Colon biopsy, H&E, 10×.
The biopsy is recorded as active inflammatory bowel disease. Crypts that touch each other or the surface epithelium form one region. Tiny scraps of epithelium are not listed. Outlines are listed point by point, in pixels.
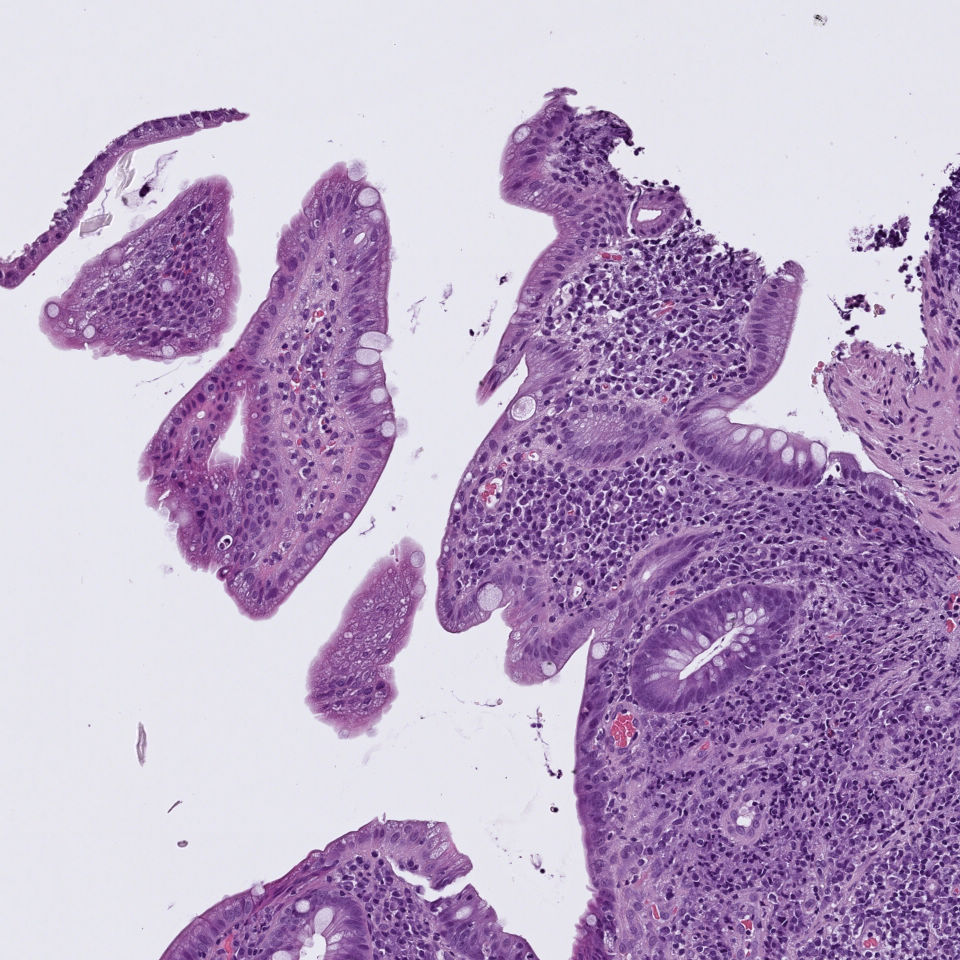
Epithelium:
(237, 112) (233, 109) (219, 108) (146, 121) (118, 138) (84, 171) (69, 193) (65, 207) (54, 214) (49, 228) (34, 242) (26, 245) (19, 256) (11, 259) (0, 258) (0, 285) (10, 289) (22, 283) (66, 240) (79, 224) (88, 205) (105, 186) (107, 174) (122, 157) (149, 145) (220, 126) (236, 118)
(564, 87) (547, 93) (553, 96) (513, 131) (502, 158) (501, 189) (506, 200) (551, 217) (556, 238) (528, 273) (493, 365) (479, 383) (478, 396) (485, 401) (524, 361) (527, 375) (467, 465) (450, 505) (437, 561) (436, 614) (446, 631) (458, 634) (486, 622) (495, 610) (501, 609) (510, 628) (507, 672) (513, 680) (528, 686) (556, 676) (574, 653) (588, 643) (575, 735) (574, 791) (593, 897) (577, 929) (571, 959) (616, 959) (621, 935) (615, 875) (619, 829) (606, 816) (608, 777) (596, 744) (607, 706) (609, 668) (634, 620) (650, 599) (709, 550) (711, 543) (703, 533) (690, 533) (652, 549) (637, 561) (621, 591) (559, 628) (546, 626) (552, 597) (540, 570) (533, 567) (501, 566) (460, 597) (454, 592) (453, 569) (471, 494) (491, 458) (515, 430) (554, 407) (567, 457) (589, 467) (617, 464) (662, 440) (674, 439) (723, 474) (783, 489) (811, 488) (833, 466) (844, 482) (857, 486) (879, 504) (912, 518) (917, 512) (898, 496) (891, 479) (875, 470) (864, 470) (850, 453) (832, 451) (819, 458) (814, 441) (780, 427) (730, 419) (730, 413) (772, 380) (786, 356) (805, 277) (803, 269) (794, 262) (788, 262) (758, 292) (746, 324) (750, 364) (736, 382) (686, 407) (671, 421) (643, 403) (584, 401) (568, 392) (580, 358) (560, 341) (539, 335) (540, 316) (547, 302) (575, 266) (591, 253) (628, 237) (659, 236) (681, 216) (685, 203) (668, 188) (628, 193) (616, 184) (609, 184) (603, 190) (574, 191) (555, 180) (548, 172) (548, 157) (572, 112) (564, 94) (576, 93)
(228, 186) (200, 181) (45, 306) (46, 332) (63, 347) (169, 362) (215, 344) (238, 291)
(344, 169) (312, 188) (268, 296) (142, 459) (185, 557) (257, 620) (353, 525) (399, 434) (383, 362) (360, 359) (363, 338) (389, 328) (390, 224) (379, 191); excluding (241, 408) (244, 424) (244, 443) (240, 460) (236, 465) (229, 462) (217, 465) (210, 461) (211, 454) (228, 430) (238, 409); excluding (330, 256) (343, 283) (343, 331) (330, 381) (355, 434) (346, 478) (312, 531) (280, 565) (268, 567) (261, 554) (292, 504) (297, 479) (274, 407) (269, 348) (319, 256)
(413, 543) (401, 544) (398, 558) (369, 576) (310, 670) (313, 710) (348, 732) (374, 722) (393, 699) (386, 665) (403, 646) (426, 588) (424, 553)
(805, 595) (786, 586) (739, 584) (676, 613) (634, 659) (635, 698) (645, 710) (677, 714) (724, 693) (789, 641); excluding (738, 630) (738, 632) (732, 637) (727, 646) (723, 647) (718, 653) (684, 678) (680, 677) (681, 672) (696, 657) (709, 649) (718, 640) (722, 641) (724, 640) (726, 635) (733, 629)
(473, 865) (441, 823) (375, 819) (313, 851) (273, 882) (228, 896) (180, 933) (160, 959) (205, 959) (230, 927) (268, 905) (279, 910) (277, 925) (257, 959) (300, 959) (303, 948) (313, 945) (315, 934) (325, 940) (322, 959) (372, 959) (364, 912) (356, 901) (324, 881) (329, 872) (361, 852) (380, 851) (411, 870) (419, 870) (439, 892) (465, 877)
(434, 902) (436, 928) (455, 951) (471, 959) (540, 959) (525, 939) (503, 929) (473, 885)
Epithelium makes up about 40% of the tissue, in 8 regions, 4 cut by the border.